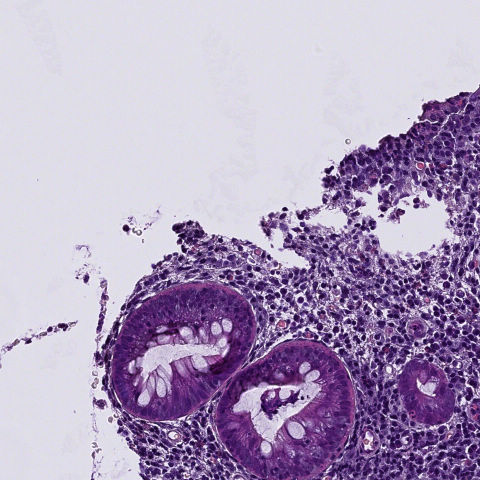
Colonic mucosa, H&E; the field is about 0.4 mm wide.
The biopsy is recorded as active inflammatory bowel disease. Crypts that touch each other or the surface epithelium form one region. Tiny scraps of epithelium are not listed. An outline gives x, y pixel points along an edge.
Epithelium makes up about 25% of the tissue, in 3 regions, 1 cut by the border.
Epithelium:
242,296 216,282 191,282 134,311 113,356 112,384 123,406 144,419 166,421 203,405 241,365 255,340 256,320; excluding 215,351 213,354 202,355 198,362 196,362 190,355 172,361 169,364 169,370 167,372 164,372 160,367 148,372 144,370 144,361 146,355 153,348 192,344
325,347 281,344 238,374 219,402 214,421 221,440 262,478 314,475 335,457 350,431 352,384 341,361; excluding 318,388 318,392 312,400 300,412 290,416 283,423 272,440 267,439 257,430 251,411 242,406 244,397 250,391 254,389 261,389 262,393 259,397 260,411 269,414 290,402 288,398 283,396 283,389 285,387 296,387 310,381
412,361 399,376 399,390 405,408 421,423 432,425 446,421 453,413 456,395 445,375 426,361